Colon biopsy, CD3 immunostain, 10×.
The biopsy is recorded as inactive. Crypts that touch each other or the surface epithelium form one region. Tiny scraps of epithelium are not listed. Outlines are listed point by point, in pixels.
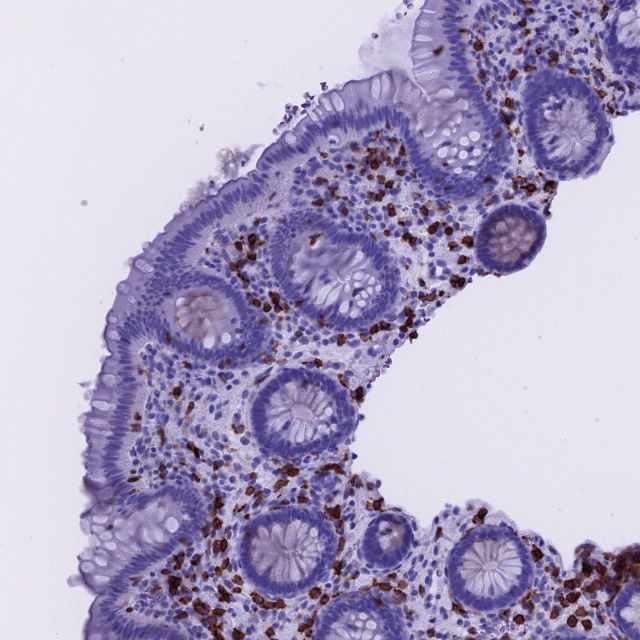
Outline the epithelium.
(478, 0) (426, 0) (411, 27) (406, 69) (326, 89) (249, 172) (199, 188) (131, 262) (105, 318) (107, 354) (83, 417) (89, 502) (80, 521) (89, 546) (79, 573) (92, 597) (83, 639) (186, 639) (138, 616) (135, 589) (154, 565) (198, 539) (207, 505) (190, 485) (145, 488) (128, 449) (145, 394) (139, 351) (146, 343) (228, 368) (254, 363) (268, 346) (267, 317) (202, 266) (210, 235) (268, 206) (287, 171) (320, 147) (375, 129) (400, 136) (414, 172) (447, 201) (472, 202) (501, 175) (509, 138) (468, 51)
(541, 71) (523, 94) (529, 143) (540, 166) (559, 176) (578, 176) (599, 158) (610, 134) (605, 109) (580, 78)
(620, 0) (607, 27) (606, 54) (614, 69) (635, 74) (639, 70) (639, 0)
(276, 220) (269, 242) (270, 266) (281, 290) (302, 314) (327, 328) (352, 331) (393, 309) (401, 273) (383, 245) (365, 234) (342, 230) (306, 206) (297, 206)
(535, 211) (507, 205) (495, 210) (481, 225) (476, 253) (487, 268) (511, 273) (526, 267) (547, 238) (547, 229)
(327, 375) (305, 368) (284, 371) (258, 394) (250, 420) (264, 452) (292, 458) (331, 451) (347, 441) (355, 428) (355, 409) (347, 392)
(319, 514) (288, 508) (259, 516) (246, 526) (237, 548) (247, 579) (267, 593) (283, 596) (300, 594) (322, 581) (338, 557) (340, 545)
(314, 639) (405, 639) (406, 629) (400, 614) (382, 600) (354, 594) (325, 612)
(399, 513) (381, 513) (367, 527) (362, 552) (364, 558) (374, 566) (390, 568) (408, 557) (412, 549) (414, 529)
(507, 525) (471, 530) (445, 564) (449, 595) (477, 611) (506, 607) (531, 584) (535, 556)
(639, 580) (627, 586) (614, 605) (619, 630) (629, 639) (639, 639)
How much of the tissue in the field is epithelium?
About 45%.